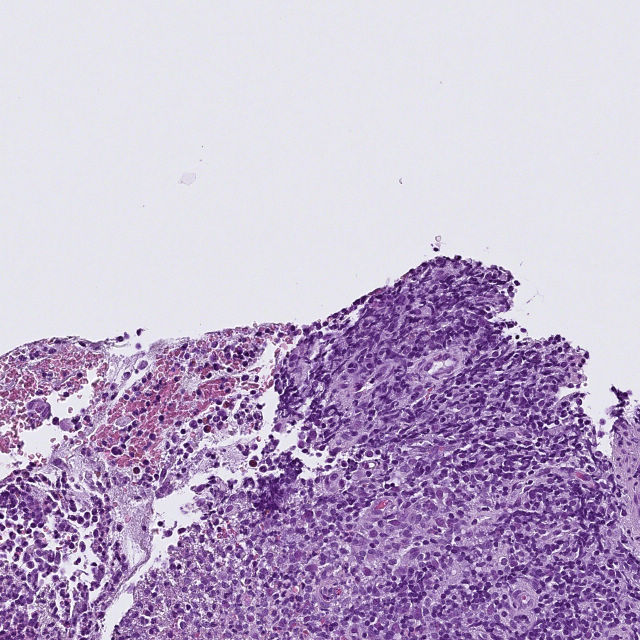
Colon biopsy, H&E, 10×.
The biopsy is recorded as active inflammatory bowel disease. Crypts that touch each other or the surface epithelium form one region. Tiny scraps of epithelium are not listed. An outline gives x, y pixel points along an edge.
There is no epithelium in this field.